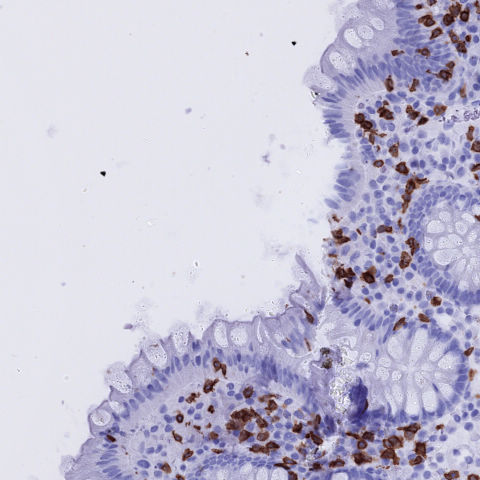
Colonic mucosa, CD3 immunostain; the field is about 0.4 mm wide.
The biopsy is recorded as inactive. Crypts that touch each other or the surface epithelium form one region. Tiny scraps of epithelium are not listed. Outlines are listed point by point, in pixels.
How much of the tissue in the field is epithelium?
About 55%.
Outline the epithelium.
423,0 359,0 319,59 310,90 328,141 344,145 334,193 324,200 335,221 357,205 366,182 354,122 359,102 394,89 435,102 458,75 452,44
438,181 408,210 407,244 429,288 458,306 477,309 479,193
470,354 449,330 325,285 299,256 300,284 279,311 218,316 200,337 188,329 148,340 129,363 110,368 117,382 88,413 88,436 64,462 63,478 143,479 128,461 134,430 188,386 216,378 296,398 343,437 422,427 473,389
187,479 299,479 291,467 278,460 237,449 207,456
313,478 313,479 390,479 385,476 380,476 378,474 375,474 366,468 359,468 356,466 344,466 338,468 332,468